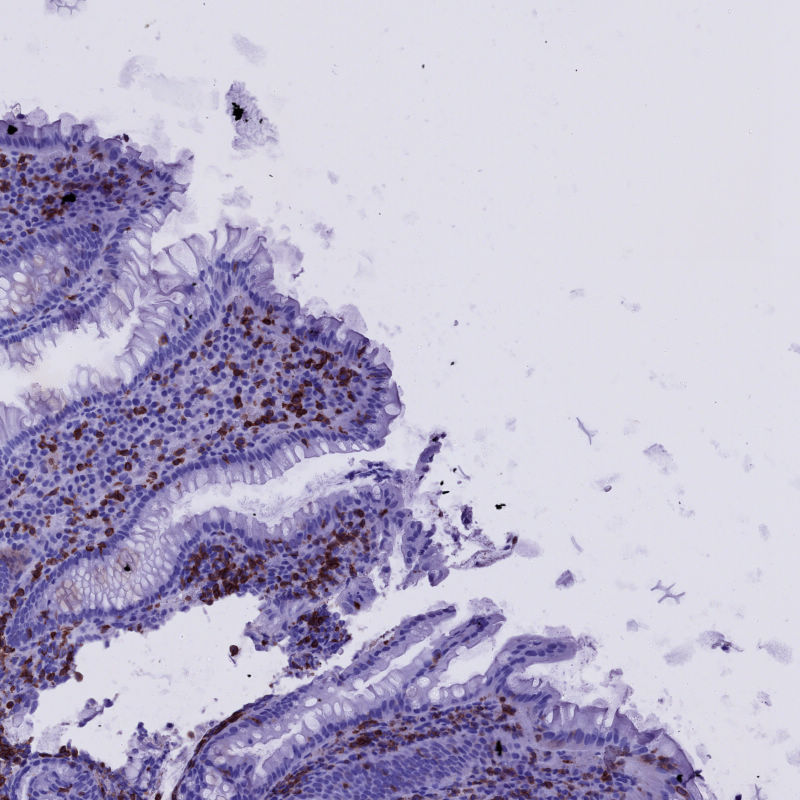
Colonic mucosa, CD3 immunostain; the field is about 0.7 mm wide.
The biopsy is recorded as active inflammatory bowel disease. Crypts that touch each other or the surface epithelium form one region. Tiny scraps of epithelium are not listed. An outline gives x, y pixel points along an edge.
Epithelium makes up about 50% of the tissue, in 6 regions, 5 cut by the border.
Epithelium:
0,117 0,154 84,156 152,187 151,196 130,207 114,225 104,214 85,216 29,235 0,252 0,332 46,315 99,263 103,268 99,287 81,304 0,338 0,369 29,370 63,335 85,333 89,327 100,333 107,326 119,331 136,319 122,353 112,362 111,375 81,366 65,390 37,389 24,395 19,405 0,402 0,493 6,467 18,451 83,411 137,391 191,350 233,298 243,299 302,343 331,352 357,369 367,384 355,411 334,425 290,430 262,445 199,458 162,476 105,540 63,561 32,590 6,623 5,644 19,648 65,627 151,610 177,585 194,551 210,536 234,537 254,553 280,555 297,551 330,528 367,512 382,522 384,539 374,566 383,584 391,583 390,563 398,546 405,573 402,589 417,585 422,576 430,585 439,585 447,568 434,533 415,516 407,491 393,481 373,478 303,501 289,515 246,513 215,505 174,519 175,512 196,493 231,490 237,485 264,486 313,459 383,448 405,411 391,351 344,318 314,314 282,292 268,239 259,231 226,223 210,232 209,241 193,233 155,251 154,236 190,208 193,160 182,151 176,160 164,161 150,146 140,147 121,135 103,136 91,119 78,121 71,115 51,120 44,112 25,114 16,108
21,554 0,551 0,604 26,565 26,558
703,798 690,756 664,726 634,720 604,700 566,699 551,675 532,670 575,658 582,641 572,636 512,636 485,671 450,682 448,671 462,653 492,641 506,621 499,613 475,615 449,628 459,612 454,604 404,619 348,666 215,729 178,790 179,799 262,799 334,738 404,715 497,699 522,714 546,749 609,753 637,768 638,799
379,589 365,579 346,587 337,601 339,614 343,617 354,617 367,610 379,596
8,787 9,799 103,799 91,772 62,757 43,756 27,762 13,775
499,742 486,734 447,733 386,758 340,765 284,799 395,799 465,777 496,758